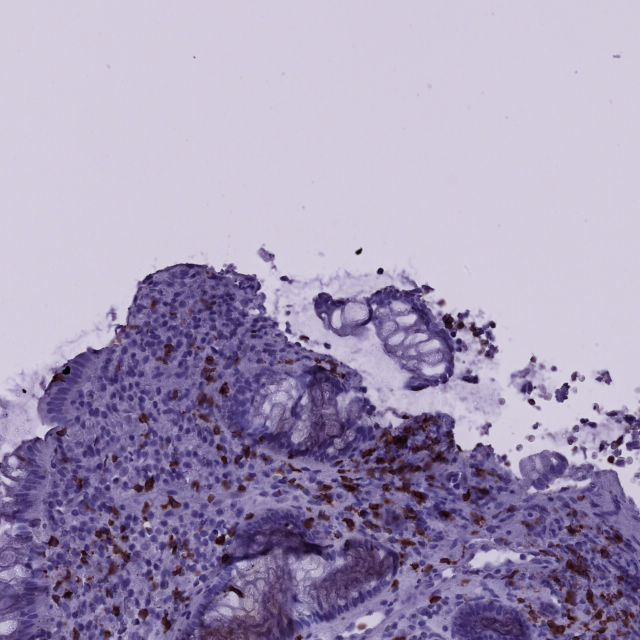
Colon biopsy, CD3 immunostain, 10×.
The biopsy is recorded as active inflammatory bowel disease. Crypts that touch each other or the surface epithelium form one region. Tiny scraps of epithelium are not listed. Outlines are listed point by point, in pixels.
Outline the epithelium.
(101, 349) (90, 347) (54, 369) (36, 405) (46, 433) (23, 440) (0, 462) (0, 639) (64, 639) (54, 627) (41, 508) (57, 445) (80, 414)
(242, 371) (217, 403) (220, 421) (241, 442) (309, 467) (328, 467) (377, 437) (370, 397) (320, 365)
(313, 299) (313, 311) (328, 332) (354, 340) (373, 335) (405, 376) (409, 393) (437, 389) (454, 374) (451, 335) (414, 290) (389, 285) (366, 296) (320, 293)
(399, 556) (367, 537) (329, 545) (315, 515) (269, 507) (237, 530) (179, 639) (296, 639) (358, 616) (395, 581)
(567, 459) (556, 451) (544, 451) (524, 458) (519, 464) (521, 483) (527, 489) (543, 489) (564, 475) (568, 468)
(451, 624) (451, 631) (457, 639) (531, 639) (531, 629) (523, 613) (493, 601) (481, 601) (461, 608)
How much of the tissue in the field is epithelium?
About 30%.